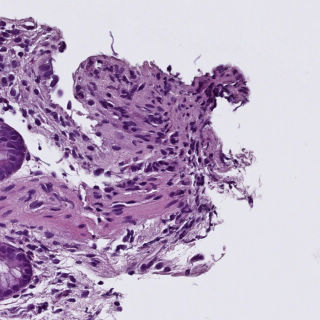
Colon biopsy, H&E, 10×.
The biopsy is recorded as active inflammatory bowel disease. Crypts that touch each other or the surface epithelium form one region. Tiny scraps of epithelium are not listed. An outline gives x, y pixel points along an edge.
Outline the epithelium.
(0, 120) (1, 182) (8, 179) (21, 168) (27, 153) (27, 148) (20, 133) (7, 123)
(0, 240) (0, 300) (26, 287) (32, 280) (33, 269) (31, 260) (21, 250)
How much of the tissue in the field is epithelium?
Under 5%.